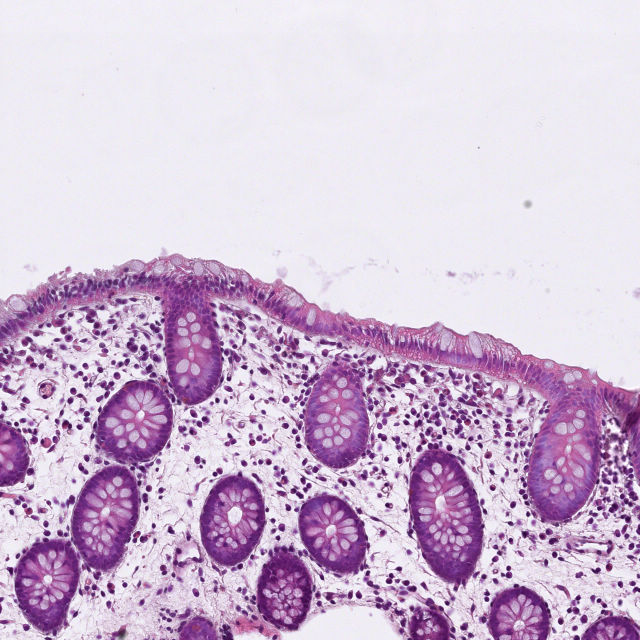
Colonic mucosa, H&E; the field is about 0.6 mm wide.
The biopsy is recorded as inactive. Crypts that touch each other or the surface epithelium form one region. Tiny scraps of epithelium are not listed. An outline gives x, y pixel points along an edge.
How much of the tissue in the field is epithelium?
About 40%.
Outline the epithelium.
0,299 1,347 56,312 120,296 154,296 165,314 164,354 170,384 189,405 211,397 221,380 224,359 215,315 217,301 248,304 293,329 348,346 480,372 538,393 549,404 529,461 527,488 540,515 554,523 568,520 580,510 599,479 602,415 614,416 623,425 639,480 639,392 615,386 577,366 524,354 487,334 476,332 473,341 468,334 441,323 414,328 323,310 280,281 264,282 221,263 215,269 204,264 198,272 178,254 147,262 134,259 92,274 52,276 32,291
149,380 129,382 97,419 96,439 117,459 145,461 159,453 170,438 175,422 172,405 164,391
342,363 322,374 305,410 307,446 321,463 336,470 357,461 371,430 363,381
0,421 0,487 8,487 26,475 30,456 21,434
121,466 107,467 90,479 71,520 74,543 87,564 100,571 123,560 141,512 137,481
242,475 222,479 206,499 200,516 202,543 221,568 246,559 259,544 267,523 260,490
315,496 304,504 298,517 304,545 322,567 343,575 356,571 369,544 362,520 345,500 328,494
430,451 418,460 412,472 410,517 431,569 440,578 459,585 475,570 483,549 485,526 477,492 465,470 452,455
58,539 36,543 15,570 19,606 27,619 46,633 64,624 81,576 77,555 67,542
180,632 180,639 219,639 210,621 200,616 193,618
280,554 263,567 258,578 258,609 273,626 293,631 307,618 314,584 309,571 297,557
415,610 409,624 411,639 450,639 450,626 433,602 428,601
496,597 488,621 494,639 547,639 552,616 540,595 525,586 516,586
582,638 639,639 639,633 629,619 623,616 610,616 597,621 586,631